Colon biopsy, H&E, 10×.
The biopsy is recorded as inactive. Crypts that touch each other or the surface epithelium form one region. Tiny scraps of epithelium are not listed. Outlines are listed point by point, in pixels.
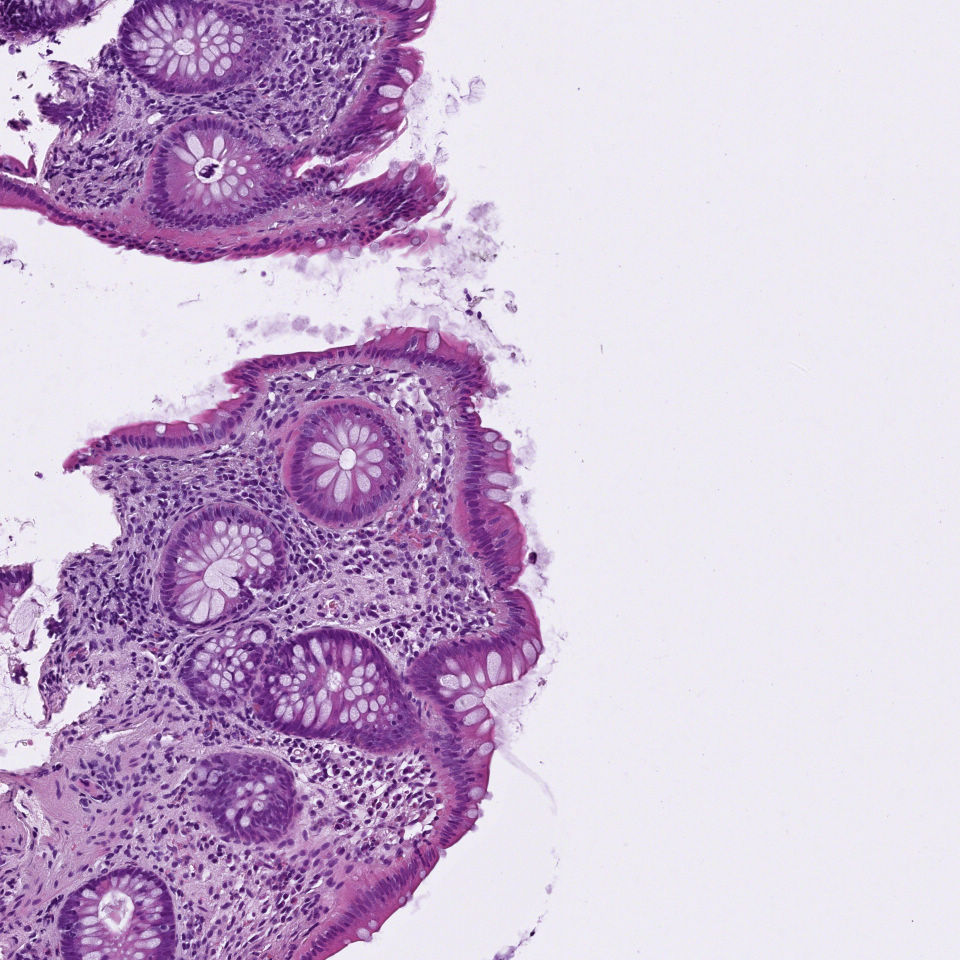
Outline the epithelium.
436,1 347,0 383,18 383,39 352,103 327,134 282,142 222,117 191,117 155,145 134,202 92,209 58,204 24,181 37,174 32,159 25,165 2,156 0,208 36,212 113,248 190,264 287,254 336,261 357,258 364,248 379,254 421,245 427,234 416,224 441,196 430,167 393,162 377,177 346,184 397,139 406,96 424,63 409,43 424,34; excluding 344,207 344,214 339,220 335,222 305,223 291,226 286,229 273,230 265,234 260,234 258,232 259,230 286,218 298,207 315,207 320,209 326,209 337,205 342,205
0,31 17,42 76,24 106,0 1,0
117,96 111,86 97,81 90,87 88,100 55,104 50,99 43,98 38,103 38,109 46,119 73,136 95,138 112,124 117,110
119,28 128,69 149,87 181,96 243,84 271,67 283,47 272,17 208,0 144,0
435,327 376,330 369,340 244,360 224,373 230,397 188,420 118,427 91,440 64,466 71,473 114,456 182,455 225,443 251,418 273,376 367,365 415,370 449,409 457,450 457,530 493,591 495,620 481,637 431,647 411,668 409,683 437,715 427,730 389,660 365,637 324,627 276,644 270,625 241,620 257,592 274,593 282,587 289,567 284,541 257,512 221,503 192,513 174,529 161,558 156,583 167,617 191,630 217,629 181,667 180,681 193,700 230,710 251,698 259,719 277,732 340,741 375,755 422,747 438,773 444,807 433,828 396,864 351,877 331,915 290,959 327,959 352,943 369,942 410,901 447,849 475,827 498,746 499,723 484,699 490,689 526,675 545,649 539,619 520,582 526,538 510,505 519,480 511,446 498,431 482,425 480,409 496,393 474,345; excluding 219,561 228,561 237,565 234,572 231,572 226,567 222,567 218,571 219,577 224,585 228,588 229,591 234,593 233,596 229,595 222,588 210,586 206,582 206,574 208,569
364,399 312,406 292,430 284,465 290,498 334,529 386,513 413,475 414,457 395,419
32,565 18,564 0,567 0,622 9,619 16,602 33,585
198,763 193,777 199,811 227,840 271,845 296,823 302,811 296,782 274,756 217,752
165,882 134,865 85,882 58,917 62,959 175,959 178,929
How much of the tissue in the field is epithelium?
About 45%.